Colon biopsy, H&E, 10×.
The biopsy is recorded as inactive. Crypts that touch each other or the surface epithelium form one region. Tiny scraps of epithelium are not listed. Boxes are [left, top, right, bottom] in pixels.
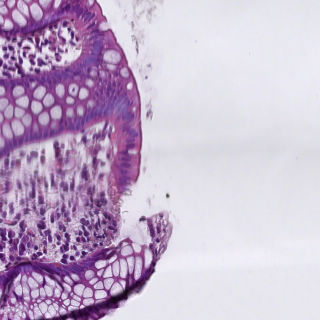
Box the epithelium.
[0, 0, 143, 211]
[0, 219, 163, 319]
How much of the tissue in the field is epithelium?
About 55%.